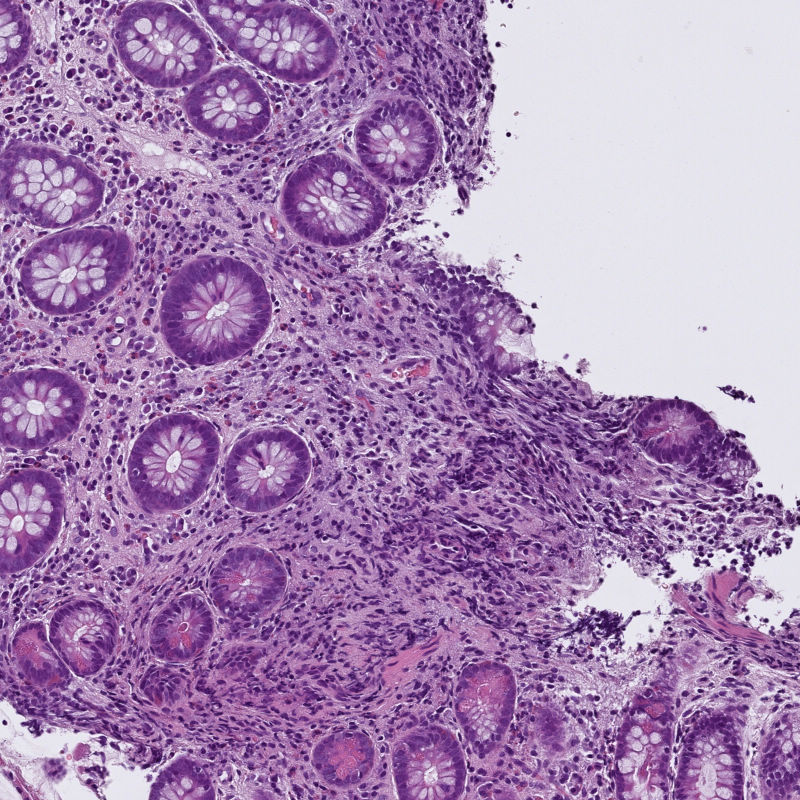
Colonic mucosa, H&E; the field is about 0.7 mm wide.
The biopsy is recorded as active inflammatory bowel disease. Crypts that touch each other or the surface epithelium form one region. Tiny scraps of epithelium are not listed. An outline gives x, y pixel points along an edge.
Epithelium:
15,0 0,0 0,74 11,71 26,58 34,37
122,14 114,30 122,62 140,80 156,88 192,85 183,106 198,130 214,139 239,143 265,129 271,118 266,94 237,67 209,73 215,49 195,22 160,1 137,2
193,0 235,53 274,77 306,83 326,74 338,57 329,27 305,8 284,0
391,94 377,99 355,132 358,159 372,176 387,186 404,188 427,174 441,140 433,118 419,103
0,155 0,210 60,229 91,217 103,201 103,182 73,157 24,144 9,145
125,234 76,229 40,241 22,262 25,294 55,316 88,310 118,286 132,264 134,251
327,153 313,157 287,180 281,211 302,238 345,248 370,238 388,206 380,189 348,160
392,258 394,268 457,316 475,358 486,370 510,380 534,366 532,360 520,357 503,344 508,334 520,341 535,329 530,316 511,294 490,285 470,269 454,267 431,256 400,252
81,385 71,375 51,369 20,371 0,379 0,444 35,450 69,437 79,427 86,407
204,256 170,282 160,323 163,339 178,357 213,366 251,350 268,329 273,308 251,267 230,257
44,471 20,471 0,483 1,575 30,567 56,540 66,497 58,480
207,421 174,413 155,421 137,440 128,477 146,515 180,510 204,492 220,452 219,439
283,428 257,431 235,446 225,464 225,489 231,502 261,513 285,504 301,489 311,458 304,442
638,416 632,431 640,448 658,462 681,467 703,482 734,494 756,468 751,455 693,402 660,399
112,610 94,599 79,599 60,608 47,626 25,624 11,643 15,664 37,684 58,680 66,670 80,677 96,674 120,640
195,595 172,600 153,621 150,644 158,657 182,663 199,655 212,639 214,617 207,604
240,546 230,550 214,567 210,590 224,615 251,625 278,604 288,578 274,555 259,547
141,679 139,684 141,691 156,705 174,705 182,700 186,692 182,676 166,667 152,667
148,799 216,799 216,791 199,762 181,757 157,778
258,648 250,644 231,646 217,666 226,677 240,680 251,675 259,666 264,656
354,730 333,732 313,753 313,764 328,785 336,789 345,789 362,782 369,776 376,761 376,752 370,739
450,731 434,725 405,736 396,746 393,773 399,799 461,797 466,762
496,661 466,667 454,693 455,716 466,739 479,754 492,753 501,746 514,714 515,677 509,667
542,706 537,711 534,735 544,750 555,756 561,754 566,747 565,720 554,706
694,643 685,644 633,697 617,733 613,770 617,799 670,799 675,698 701,660 701,649
744,709 711,710 695,723 683,743 675,799 745,799 743,732 748,719
797,712 780,714 760,742 757,766 764,799 788,799 799,781
Epithelium makes up about 30% of the tissue, in 27 regions, 11 cut by the border.